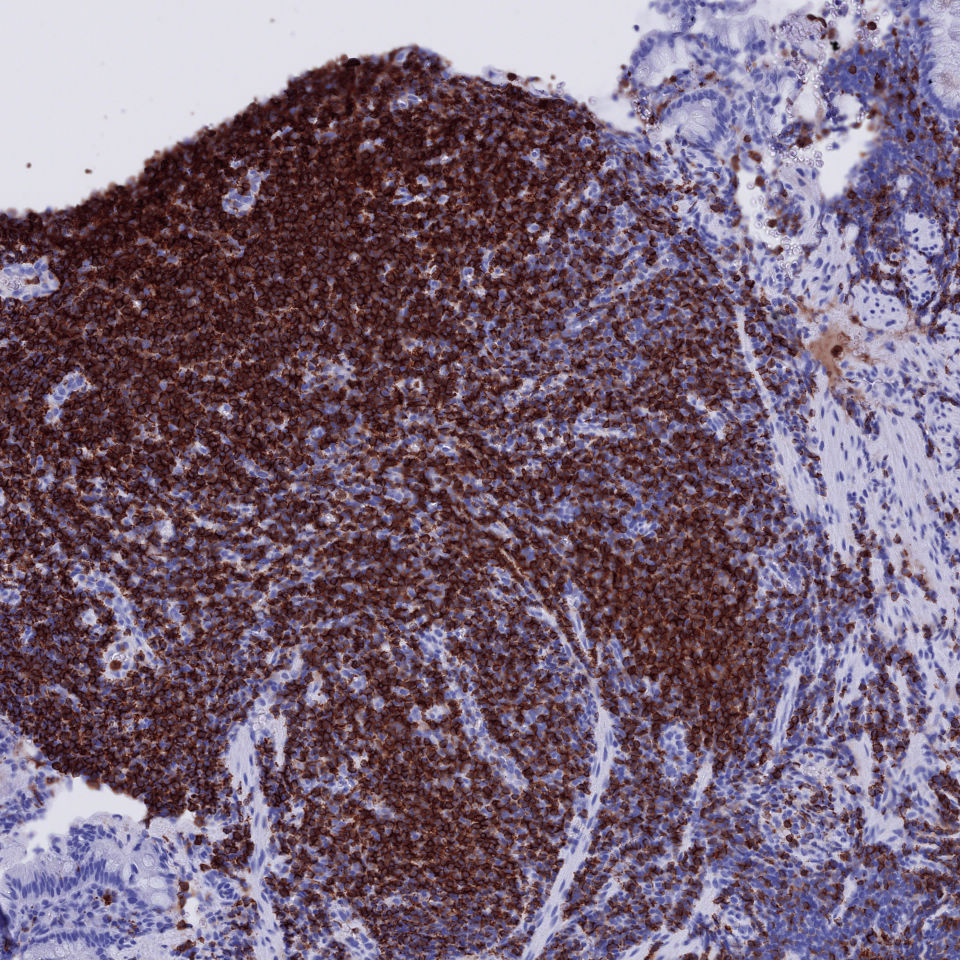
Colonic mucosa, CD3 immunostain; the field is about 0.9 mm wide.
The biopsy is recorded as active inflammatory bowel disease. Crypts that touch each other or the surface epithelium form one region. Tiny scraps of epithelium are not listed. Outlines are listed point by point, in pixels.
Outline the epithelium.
624,81 630,93 650,99 666,85 657,81 666,57 675,63 680,49 688,53 697,47 729,57 764,55 772,49 771,26 749,16 747,4 735,0 659,0 657,10 674,28 652,31 639,42
656,114 655,121 660,126 672,127 683,145 707,160 720,160 719,149 725,142 731,119 723,95 712,90 688,93 672,100
753,71 750,76 752,81 764,90 771,101 796,102 804,91 804,79 790,69 780,69 765,63
895,0 910,6 927,98 947,118 959,119 959,0
176,878 168,856 137,820 96,811 74,817 64,833 48,836 41,855 4,871 0,898 9,920 16,922 23,902 60,897 99,882 117,888 135,908 161,916 178,906
19,957 21,959 119,959 129,951 130,939 125,933 115,929 69,926 52,929 31,939 21,948
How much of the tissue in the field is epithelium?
Under 5%.